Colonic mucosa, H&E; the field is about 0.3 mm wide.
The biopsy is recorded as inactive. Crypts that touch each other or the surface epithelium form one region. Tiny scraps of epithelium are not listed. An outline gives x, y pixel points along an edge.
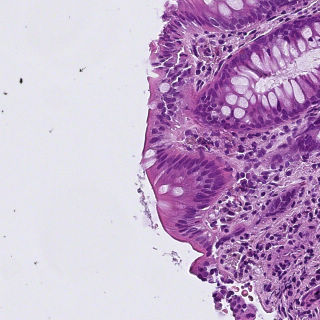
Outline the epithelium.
304,0 176,0 165,11 163,30 150,46 155,76 148,79 149,109 140,163 162,226 199,254 190,270 203,281 211,275 208,268 215,262 217,247 246,226 240,223 225,233 209,229 212,206 233,179 234,169 217,155 183,150 175,140 176,131 192,120 217,130 258,132 294,120 318,105 319,13 285,23 256,39 200,90 193,86 188,41 201,31 233,31 262,23
319,116 309,122 286,150 288,157 319,152
299,189 296,186 292,186 280,193 274,201 268,204 258,214 256,218 261,221 269,220 286,211 296,197
218,286 218,290 212,295 216,309 220,310 222,308 222,301 225,300 229,304 235,319 255,319 257,309 253,305 246,303 240,296 221,284
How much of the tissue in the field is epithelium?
About 55%.